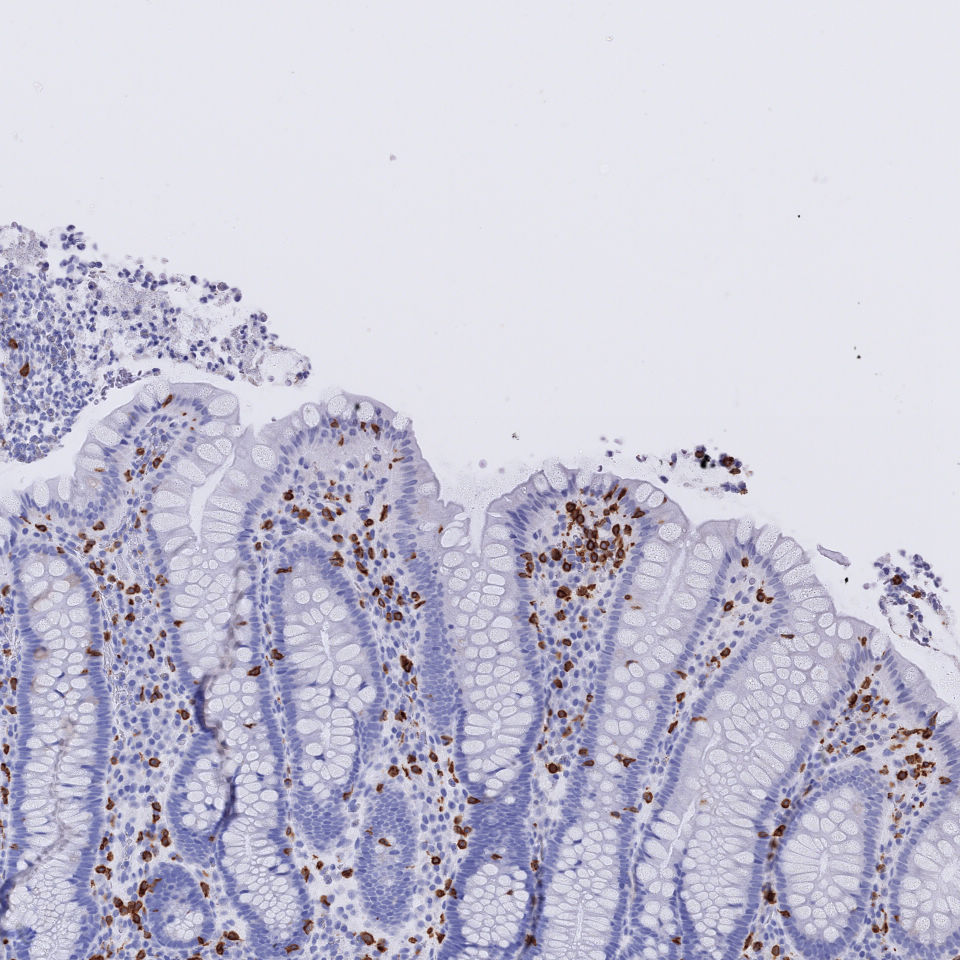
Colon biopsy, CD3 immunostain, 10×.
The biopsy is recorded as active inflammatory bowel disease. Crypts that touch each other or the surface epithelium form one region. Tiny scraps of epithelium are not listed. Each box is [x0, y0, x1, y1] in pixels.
Epithelium makes up about 65% of the tissue, in 3 regions, 1 cut by the border.
Epithelium:
[0, 380, 959, 959]
[143, 863, 215, 950]
[353, 780, 419, 936]